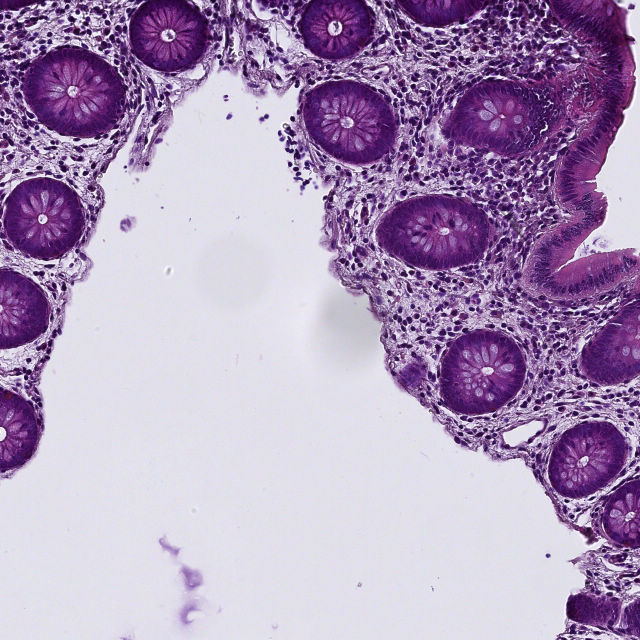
Colonic mucosa, H&E; the field is about 0.6 mm wide.
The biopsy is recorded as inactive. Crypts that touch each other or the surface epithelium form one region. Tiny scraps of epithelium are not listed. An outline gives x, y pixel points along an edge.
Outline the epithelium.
33,64 24,81 24,93 34,113 49,128 86,139 109,131 121,118 126,88 112,66 95,53 66,46
130,23 130,44 136,56 145,65 166,74 180,73 195,66 209,47 211,36 209,24 199,9 187,0 150,0
298,24 305,47 335,62 357,55 375,33 375,17 364,0 312,0
311,91 305,99 303,117 309,135 325,152 342,162 362,166 376,162 394,147 399,132 397,119 388,102 373,88 342,80 324,83
396,0 409,17 424,26 432,28 441,28 454,23 462,22 474,16 483,9 489,1
549,0 562,25 581,44 583,64 574,73 559,70 530,86 489,79 460,99 442,132 457,143 515,158 562,123 589,115 557,174 556,190 566,219 536,245 526,278 537,291 555,298 580,298 637,278 628,304 581,354 586,375 612,386 639,375 639,251 627,248 571,259 605,218 608,206 597,176 633,95 636,64 625,17 614,1
27,180 6,202 5,231 16,248 29,256 58,258 72,249 82,234 83,206 62,182 52,178
378,226 377,240 387,252 432,271 475,262 485,252 493,233 483,211 460,198 441,194 400,203
8,268 0,268 0,351 37,339 47,329 51,311 43,290
498,331 467,333 443,358 440,392 453,411 471,416 494,412 522,387 525,357 511,338
0,389 0,471 4,472 32,458 41,438 41,421 26,400
608,422 588,421 576,425 554,445 549,479 560,494 582,499 616,478 629,448 619,430
639,480 622,486 612,495 602,517 607,537 634,549 639,548
568,600 567,616 589,626 605,626 621,635 639,638 639,598 630,605 584,593
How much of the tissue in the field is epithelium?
About 40%.